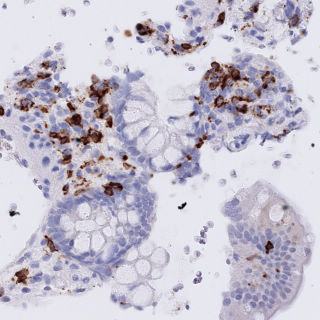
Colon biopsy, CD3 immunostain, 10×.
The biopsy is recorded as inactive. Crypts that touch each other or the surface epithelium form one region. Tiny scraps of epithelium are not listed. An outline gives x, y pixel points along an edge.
Epithelium makes up about 35% of the tissue, in 3 regions, 1 cut by the border.
Epithelium:
133,72 124,80 113,106 117,137 128,156 139,166 152,172 171,171 180,176 193,165 198,156 198,148 207,139 206,117 199,110 190,114 186,118 188,126 173,134 175,149 179,154 178,158 173,161 165,160 162,164 158,164 157,158 165,153 165,148 150,151 146,145 141,145 141,141 149,136 151,127 146,125 141,128 138,119 128,121 125,118 126,112 138,110 141,104 146,106 150,104 149,100 139,91 139,84 143,80 142,74
60,200 46,224 56,248 112,281 110,299 121,309 155,307 155,290 148,281 162,276 170,254 152,242 148,254 140,250 156,221 156,196 140,179 111,181
263,184 242,190 223,208 234,250 231,287 222,300 223,319 273,318 295,301 311,261 312,247 301,217 281,194